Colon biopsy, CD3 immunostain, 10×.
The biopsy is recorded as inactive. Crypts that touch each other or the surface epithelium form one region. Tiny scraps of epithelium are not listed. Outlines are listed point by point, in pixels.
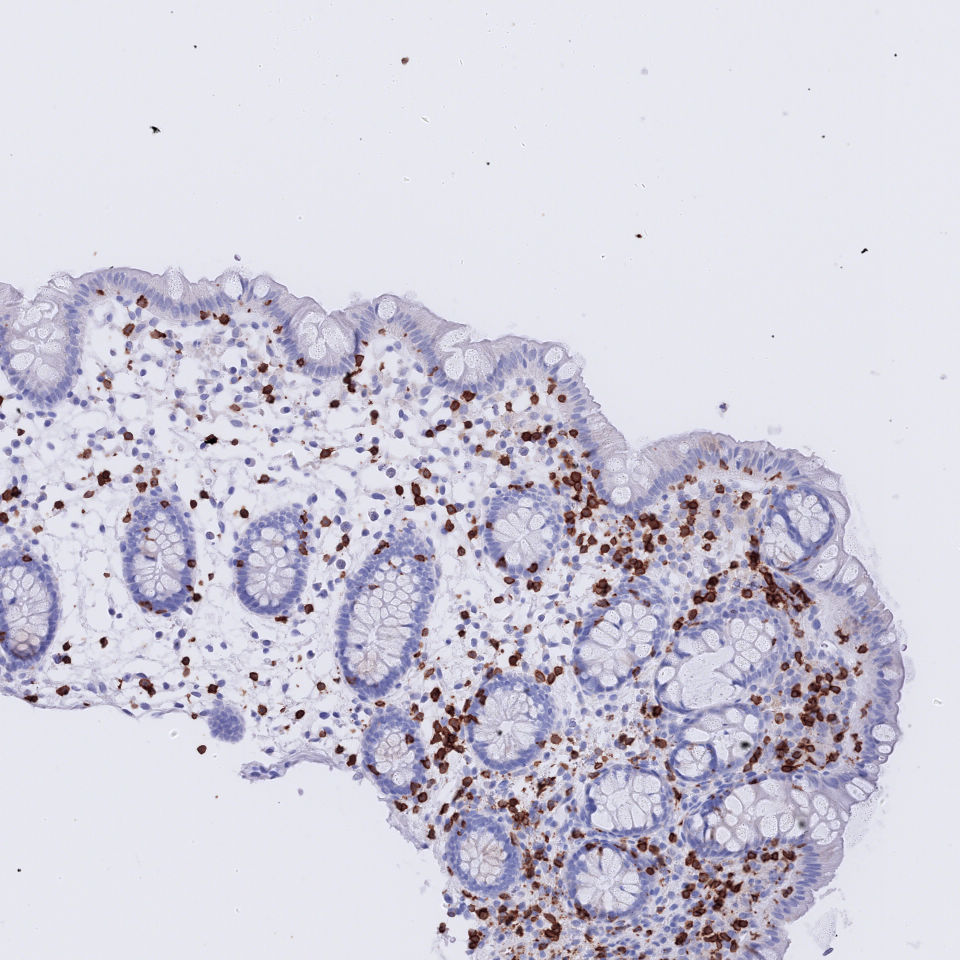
Epithelium:
(0, 281) (0, 368) (20, 399) (37, 410) (56, 408) (78, 383) (88, 321) (100, 303) (113, 297) (133, 301) (174, 324) (202, 323) (241, 311) (256, 315) (271, 329) (287, 364) (315, 380) (354, 375) (374, 339) (389, 336) (424, 365) (434, 387) (465, 401) (491, 397) (511, 380) (531, 376) (561, 409) (600, 504) (620, 517) (640, 515) (705, 473) (779, 484) (751, 547) (767, 568) (798, 580) (825, 599) (832, 612) (830, 633) (863, 658) (861, 739) (855, 756) (838, 772) (778, 765) (728, 784) (684, 818) (682, 834) (690, 851) (703, 859) (738, 860) (780, 849) (789, 853) (796, 865) (789, 884) (771, 901) (758, 930) (730, 959) (784, 959) (791, 943) (784, 926) (804, 916) (815, 904) (814, 893) (836, 877) (852, 807) (870, 804) (879, 791) (882, 766) (904, 733) (898, 715) (908, 680) (903, 633) (865, 565) (845, 550) (847, 521) (838, 516) (836, 507) (847, 502) (823, 484) (833, 474) (816, 457) (767, 440) (736, 440) (706, 429) (663, 437) (634, 451) (602, 412) (583, 381) (583, 365) (562, 342) (514, 334) (479, 341) (467, 335) (459, 340) (468, 330) (466, 324) (447, 320) (406, 295) (386, 292) (328, 313) (312, 297) (296, 296) (267, 273) (250, 277) (239, 269) (227, 269) (213, 280) (202, 277) (193, 282) (180, 271) (173, 274) (167, 269) (160, 274) (110, 266) (78, 277) (61, 273) (68, 286) (53, 281) (24, 305) (23, 291)
(158, 499) (137, 511) (120, 549) (134, 601) (144, 610) (169, 614) (194, 598) (196, 540) (181, 510)
(295, 508) (281, 507) (251, 523) (237, 549) (233, 586) (244, 606) (260, 616) (289, 610) (307, 586) (314, 527)
(518, 481) (500, 489) (490, 502) (484, 521) (485, 551) (503, 573) (530, 577) (555, 558) (561, 509) (544, 488)
(10, 550) (0, 556) (0, 643) (8, 655) (6, 667) (24, 671) (45, 656) (62, 618) (61, 593) (50, 566) (35, 555)
(416, 537) (382, 544) (347, 579) (335, 620) (336, 655) (347, 684) (362, 697) (388, 694) (428, 634) (438, 583) (432, 555)
(593, 605) (571, 660) (583, 687) (595, 694) (618, 691) (660, 657) (652, 676) (655, 697) (681, 718) (667, 757) (669, 773) (686, 784) (702, 785) (742, 769) (766, 738) (771, 718) (739, 699) (752, 685) (772, 679) (786, 661) (791, 626) (785, 613) (763, 599) (733, 602) (673, 636) (662, 655) (669, 603) (654, 582) (628, 580); excluding (730, 648) (732, 651) (731, 656) (712, 671) (713, 675) (696, 685) (691, 691) (691, 698) (687, 700) (685, 697) (686, 686) (681, 681) (679, 672) (684, 664) (693, 659) (694, 655) (681, 645) (689, 643) (692, 647) (698, 648) (698, 653) (701, 655) (704, 653) (716, 653) (722, 648)
(218, 704) (208, 714) (208, 726) (213, 736) (222, 742) (238, 742) (243, 738) (245, 732) (245, 720) (242, 714) (229, 704)
(392, 710) (375, 718) (369, 725) (361, 743) (363, 765) (381, 792) (395, 805) (399, 797) (415, 796) (427, 781) (429, 756) (420, 735) (420, 726) (412, 718)
(497, 670) (487, 675) (466, 705) (464, 726) (472, 750) (484, 765) (509, 772) (528, 765) (544, 749) (557, 720) (557, 707) (548, 692) (530, 678)
(593, 774) (584, 792) (580, 818) (595, 833) (605, 832) (593, 824) (591, 816) (595, 812) (608, 813) (608, 820) (614, 825) (609, 832) (613, 837) (648, 835) (669, 820) (675, 790) (651, 766) (618, 763)
(470, 815) (459, 821) (445, 846) (445, 859) (465, 888) (482, 896) (496, 897) (515, 881) (520, 867) (519, 850) (505, 827) (489, 817)
(586, 843) (573, 854) (565, 872) (567, 892) (577, 913) (598, 922) (635, 917) (653, 893) (653, 868) (620, 843)
Epithelium makes up about 45% of the tissue, in 13 regions, 2 cut by the border.